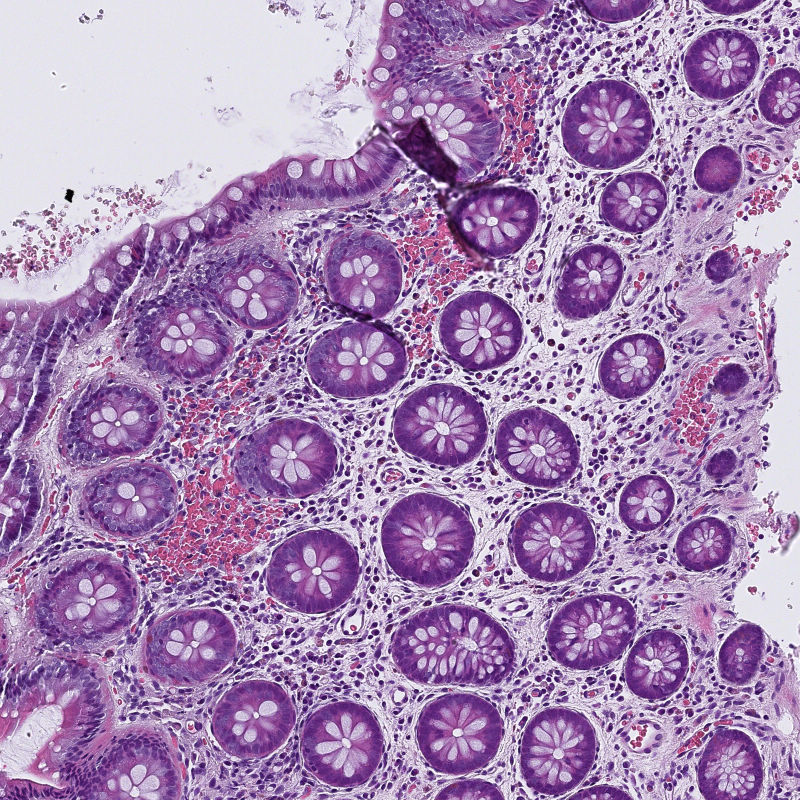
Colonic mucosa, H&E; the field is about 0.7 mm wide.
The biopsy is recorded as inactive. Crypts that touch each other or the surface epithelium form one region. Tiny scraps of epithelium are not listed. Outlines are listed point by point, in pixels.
Epithelium makes up about 45% of the tissue, in 41 regions, 8 cut by the border.
Epithelium:
553,0 384,0 367,78 376,133 353,156 287,157 236,179 189,215 143,225 112,245 72,294 52,303 0,302 0,551 30,533 44,477 32,445 63,384 63,350 109,325 143,266 184,259 196,245 216,245 254,221 374,194 408,161 449,185 474,177 495,156 503,131 468,58 476,47 535,22
601,80 572,99 565,112 562,137 568,152 580,163 597,170 613,170 635,161 647,150 655,122 647,101 637,90 621,81
577,0 592,16 613,23 640,16 654,0
714,29 690,47 685,74 697,93 711,100 723,100 751,84 760,57 754,42 743,32
700,0 709,9 726,16 751,11 766,0
794,68 775,72 767,80 758,99 760,110 767,120 785,127 799,119 799,71
296,280 279,259 260,247 229,253 215,262 198,286 187,290 168,287 147,302 127,350 146,371 160,378 192,382 216,374 233,347 232,335 217,314 255,330 275,326 298,303
365,230 339,234 324,264 334,302 361,321 328,332 308,358 308,371 316,385 343,399 385,393 401,379 408,362 404,341 389,326 376,321 387,315 400,297 402,268 391,243
455,205 448,219 455,241 485,258 520,250 531,238 539,214 534,196 514,186 478,187
603,244 583,247 566,263 555,300 569,319 590,318 609,308 621,286 623,261 615,250
631,172 620,175 606,188 601,198 601,209 606,220 615,228 639,234 659,221 667,206 668,194 663,184 654,176 645,172
725,145 718,145 708,150 700,158 694,172 701,188 713,194 731,190 738,183 743,170 736,152
724,250 713,252 704,264 705,275 716,284 732,278 738,271 737,265 729,253
58,426 60,455 70,464 84,466 142,453 156,438 164,416 155,398 141,386 94,383
421,388 397,411 397,442 405,451 433,464 456,468 471,462 486,444 489,430 480,403 462,388 447,383
488,291 462,295 444,311 440,321 440,339 449,355 471,372 504,366 516,356 524,336 512,307
651,335 625,336 606,351 599,367 599,378 606,392 622,400 633,400 657,383 666,365 666,355 660,342
741,366 730,364 724,367 713,380 714,390 720,394 734,394 744,388 749,377
163,467 132,463 103,470 87,482 82,505 97,526 115,537 135,539 170,515 177,499 175,481
332,437 319,425 301,419 277,421 238,445 235,479 257,495 313,495 324,489 335,472 338,452
416,493 396,504 385,518 382,550 399,575 433,588 450,582 464,570 472,556 476,534 467,516 451,501 431,493
513,412 502,422 496,438 496,453 512,478 551,489 567,482 581,458 569,427 539,407
547,502 530,508 518,519 512,542 517,561 526,574 543,582 557,583 586,567 594,555 596,538 582,510 561,502
658,475 639,476 624,489 620,497 619,514 623,522 634,531 641,533 654,531 662,526 672,513 675,505 674,491 667,481
728,448 720,449 707,463 707,474 713,480 720,481 727,479 739,466 740,462 737,455
0,616 0,742 38,710 61,715 29,767 40,781 10,777 0,762 0,799 180,799 181,767 166,733 117,728 99,665 64,650 21,659
134,580 103,554 76,559 36,591 30,607 36,635 57,646 80,646 118,633 138,608
223,613 179,610 161,618 142,642 143,669 174,687 199,684 217,674 233,657 237,642 234,628
328,529 301,533 285,542 268,568 270,590 296,611 315,615 333,610 357,586 358,555 343,537
393,638 392,655 399,669 425,685 491,686 511,674 517,662 516,647 504,628 482,610 462,604 422,611
627,600 597,594 566,605 547,633 555,659 573,670 587,671 619,658 637,630 637,615
669,630 655,630 643,636 627,657 626,681 631,691 643,699 659,701 669,697 686,676 690,662 687,648
715,517 703,517 692,522 680,533 675,550 685,568 702,573 729,560 736,543 725,522
752,623 733,632 719,652 718,666 722,677 736,685 746,684 755,676 764,654 766,641 763,632
273,682 247,681 221,700 212,729 228,753 259,758 276,750 287,738 296,716 287,694
352,701 319,710 302,736 309,769 326,783 342,788 364,783 376,771 385,747 375,717
469,693 443,696 418,720 417,741 435,769 451,775 486,766 497,753 504,730 497,710
562,707 539,713 526,728 520,749 524,779 532,789 550,796 576,787 596,756 592,725 581,714
719,730 699,760 699,790 705,799 757,799 764,785 765,771 756,745 748,735 736,729
505,799 494,785 482,779 454,783 442,790 435,799
569,799 633,799 628,793 612,785 593,786